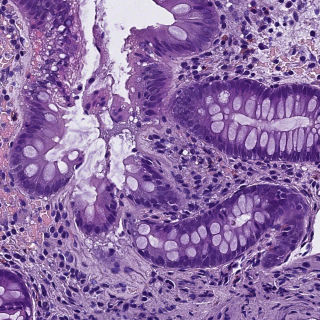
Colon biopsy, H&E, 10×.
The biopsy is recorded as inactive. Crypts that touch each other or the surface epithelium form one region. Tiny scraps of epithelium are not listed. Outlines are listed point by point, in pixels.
Epithelium makes up about 45% of the tissue, in 4 regions, 3 cut by the border.
Epithelium:
10,0 35,40 33,60 20,90 22,128 9,154 10,171 18,185 38,198 69,188 68,210 80,230 93,238 117,228 126,204 159,211 173,203 176,194 155,155 139,148 123,160 124,180 120,186 106,175 97,174 84,184 77,182 85,155 77,147 64,147 67,111 73,106 69,80 79,66 82,23 76,0
83,99 89,116 138,122 144,129 174,122 232,158 319,164 318,88 299,82 266,86 250,79 229,79 174,90 176,61 206,49 217,33 219,20 210,0 153,0 173,21 129,37 125,83 129,100 107,90
309,207 291,189 258,184 241,188 185,221 164,222 131,213 126,232 133,249 146,261 167,270 194,270 237,260 274,231 263,265 271,268 297,248
0,268 0,319 31,319 33,303 24,279 17,273